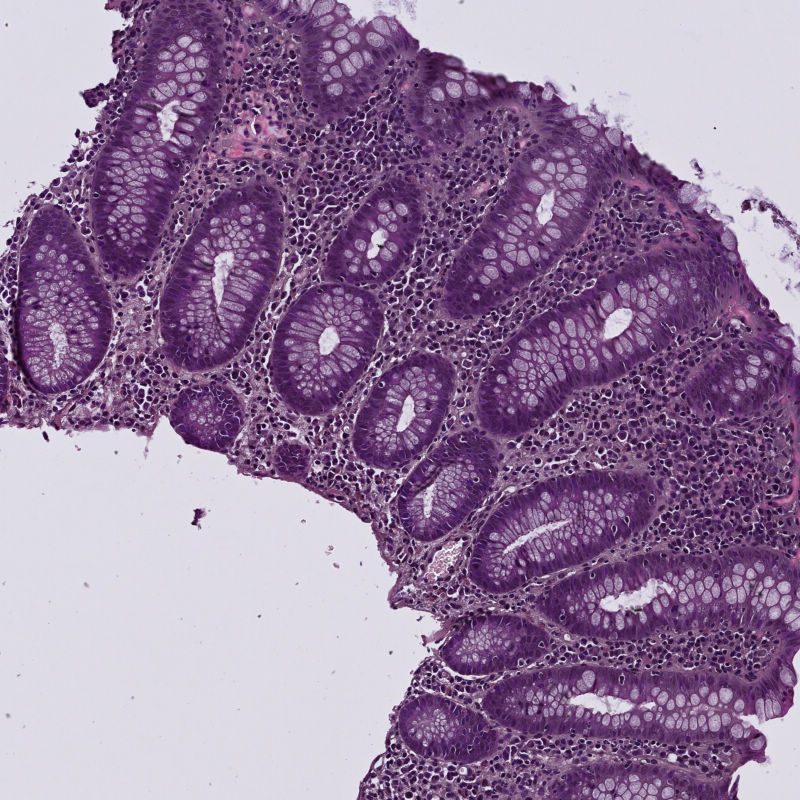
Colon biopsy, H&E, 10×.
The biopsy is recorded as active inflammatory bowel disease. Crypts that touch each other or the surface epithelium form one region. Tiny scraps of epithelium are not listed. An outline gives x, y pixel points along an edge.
Epithelium:
215,0 160,0 138,81 97,161 93,229 103,268 116,281 130,280 151,260 182,176 223,102 224,26
237,0 296,38 304,93 323,117 349,113 392,60 408,56 419,74 407,114 433,152 459,143 486,110 517,106 532,118 537,142 514,163 504,193 448,274 441,306 454,320 486,312 545,274 582,237 614,181 653,188 686,218 686,244 636,258 510,339 477,393 476,413 487,432 521,435 578,391 628,373 678,334 725,313 745,314 751,332 707,363 684,397 691,409 719,418 747,416 783,398 795,421 799,495 799,349 748,275 735,233 714,216 700,183 642,155 622,132 565,102 553,84 470,71 453,56 422,48 393,16 355,21 337,0; excluding 623,310 625,314 630,317 627,326 619,334 606,338 605,333 607,328 607,321 616,311
48,207 33,220 20,255 12,341 26,384 54,396 76,387 100,364 114,313 75,226 61,210
271,183 250,182 222,194 203,214 174,264 161,297 162,350 177,369 192,373 215,369 233,359 249,338 274,284 284,247 284,211
408,175 389,179 334,242 323,271 326,281 305,292 278,326 272,383 285,404 301,413 321,415 339,405 372,360 385,317 375,294 363,286 392,278 423,228 427,186
0,326 0,413 7,406 8,387 10,383 9,366 5,355 4,337
445,358 418,353 375,383 353,433 361,460 392,469 412,461 434,440 456,387 455,371
185,390 171,409 174,429 190,445 223,452 232,445 244,423 243,402 224,385 203,384
290,441 283,443 272,456 272,466 274,472 281,479 298,483 303,481 309,473 310,453 301,443
492,440 477,431 453,435 413,471 396,498 406,533 423,543 436,541 484,501 499,471
654,482 636,470 589,470 514,494 478,536 472,580 503,594 599,556 650,523 659,500
441,655 451,669 463,675 497,674 542,657 548,649 548,636 525,617 472,614 462,619
799,558 747,546 721,555 658,549 571,576 537,599 538,610 557,626 603,641 714,629 767,634 778,649 755,682 704,669 640,672 581,664 508,678 486,695 483,707 499,724 529,735 727,743 743,765 763,763 768,743 748,718 781,718 794,704; excluding 652,587 653,593 650,599 642,604 629,606 621,604 616,610 609,610 603,606 603,601 608,597 612,597 616,600 621,596 629,597 650,585
400,711 402,739 423,757 469,764 490,757 497,748 499,736 482,716 440,695 414,698
550,788 553,799 738,799 737,788 725,780 637,762 574,766
Epithelium makes up about 55% of the tissue, in 15 regions, 5 cut by the border.